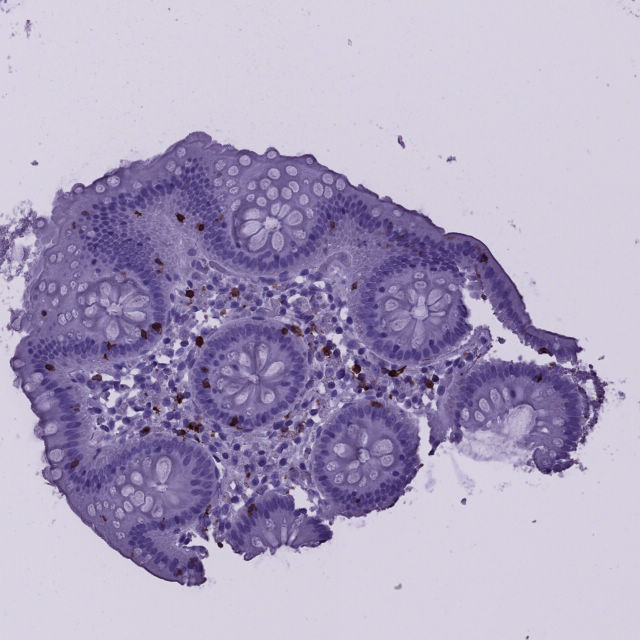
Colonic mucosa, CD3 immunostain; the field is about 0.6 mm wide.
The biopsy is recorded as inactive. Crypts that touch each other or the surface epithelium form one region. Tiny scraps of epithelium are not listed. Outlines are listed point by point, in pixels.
Epithelium makes up about 70% of the tissue, in 4 regions.
Epithelium:
(579, 346) (534, 324) (513, 281) (473, 237) (446, 232) (310, 154) (258, 153) (204, 132) (58, 194) (36, 231) (38, 254) (10, 321) (23, 334) (10, 365) (37, 418) (45, 479) (114, 550) (158, 577) (201, 581) (204, 567) (177, 546) (176, 535) (216, 500) (215, 464) (201, 447) (170, 435) (94, 444) (89, 402) (70, 377) (157, 343) (183, 240) (245, 275) (295, 274) (334, 253) (350, 254) (349, 312) (357, 332) (396, 363) (445, 357) (470, 329) (467, 281) (538, 352) (571, 362)
(274, 321) (231, 322) (205, 343) (189, 374) (203, 415) (228, 428) (250, 431) (266, 427) (297, 403) (307, 378) (304, 350) (286, 327)
(424, 412) (433, 450) (486, 433) (502, 451) (528, 453) (544, 474) (574, 464) (571, 454) (583, 424) (578, 391) (555, 367) (503, 360) (460, 376) (436, 408)
(415, 421) (378, 400) (345, 404) (322, 428) (312, 454) (313, 475) (324, 494) (318, 516) (287, 495) (268, 494) (223, 524) (225, 542) (237, 553) (252, 555) (284, 546) (314, 546) (329, 539) (321, 519) (364, 516) (391, 506) (420, 465)